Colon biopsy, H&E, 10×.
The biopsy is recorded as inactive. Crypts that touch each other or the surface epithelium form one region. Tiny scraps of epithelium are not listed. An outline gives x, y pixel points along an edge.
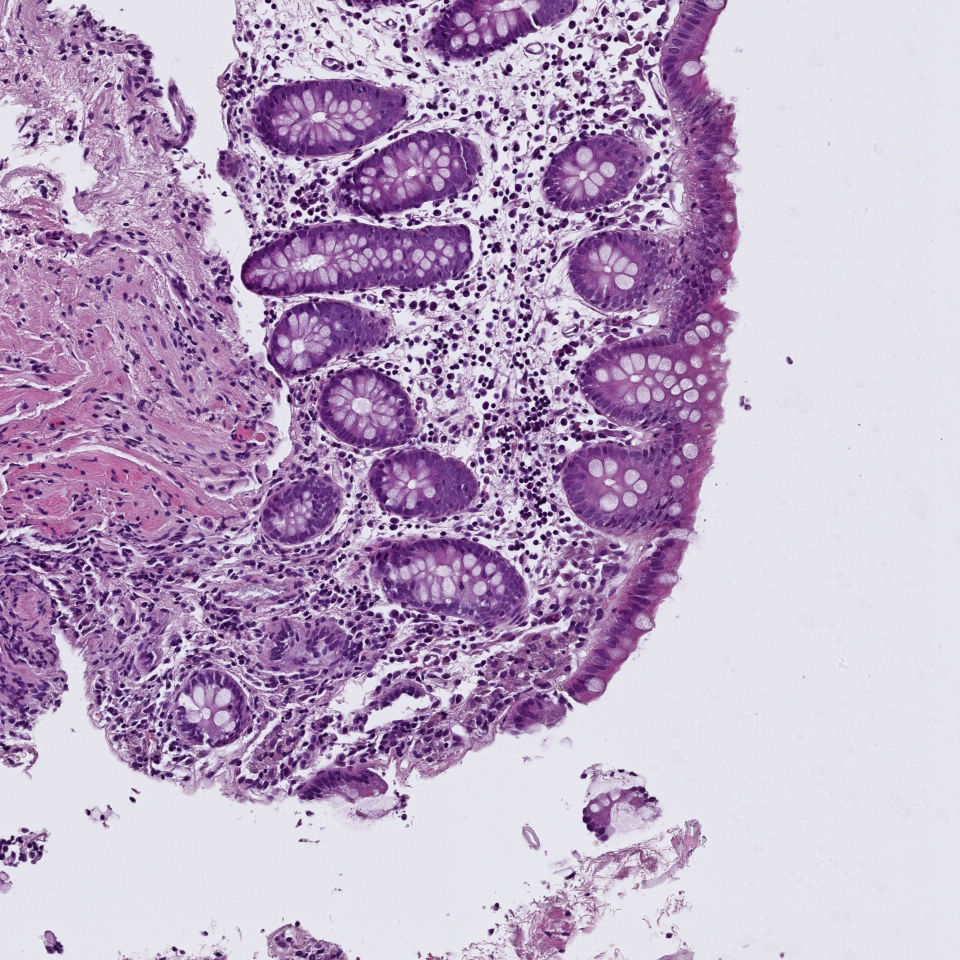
Epithelium:
408,102 399,90 368,81 307,80 274,87 252,111 252,123 264,143 285,155 332,157 387,133
427,47 448,61 479,58 563,21 580,0 458,0 435,21
729,0 682,0 660,60 680,140 682,226 669,233 596,234 575,249 568,265 574,290 596,308 623,313 651,307 659,314 649,333 595,352 580,378 583,395 598,412 650,438 629,447 584,447 569,459 562,477 573,512 590,527 636,544 641,558 562,691 534,693 511,711 504,728 514,735 553,725 573,702 586,705 604,694 654,627 695,528 725,410 728,364 722,354 732,329 732,314 721,298 735,253 735,193 728,178 735,168 735,119 710,87 702,59
241,279 251,292 276,298 383,286 416,290 467,270 473,241 463,225 304,226 255,252 242,266
481,154 460,136 419,131 362,161 338,185 334,199 356,215 399,214 456,194 481,170
634,131 617,128 613,134 585,138 558,153 542,181 547,202 556,209 579,214 624,199 646,164
390,330 369,311 345,301 303,303 285,313 276,325 268,359 282,376 299,378 314,373 342,353 381,347
327,383 319,400 319,413 338,439 362,449 381,450 401,445 412,436 418,419 409,397 393,378 361,367 342,371
338,486 328,478 311,476 278,492 262,509 263,530 268,537 285,545 300,544 320,536 342,508 343,496
368,476 381,507 408,519 462,512 479,491 476,478 463,463 426,449 377,461
353,648 345,632 329,621 284,619 270,636 264,660 271,669 303,669 313,677 348,661
372,556 371,576 388,597 421,611 479,623 492,638 500,625 519,618 527,604 527,588 518,571 494,550 467,539 409,538 388,542
206,670 194,675 179,695 187,697 193,706 176,706 176,724 182,736 194,745 218,749 241,736 250,715 240,686 220,670
388,784 372,765 327,768 306,781 298,795 303,803 320,803 332,798 351,803 383,794
424,691 422,688 413,683 404,683 396,687 383,697 382,702 385,706 388,706 400,698 402,695 411,696 418,699 424,696
644,788 616,788 592,799 584,809 585,825 600,841 608,841 615,832 613,814 621,806 627,806 637,816 655,811 655,801
Epithelium makes up about 30% of the tissue, in 16 regions, 2 cut by the border.